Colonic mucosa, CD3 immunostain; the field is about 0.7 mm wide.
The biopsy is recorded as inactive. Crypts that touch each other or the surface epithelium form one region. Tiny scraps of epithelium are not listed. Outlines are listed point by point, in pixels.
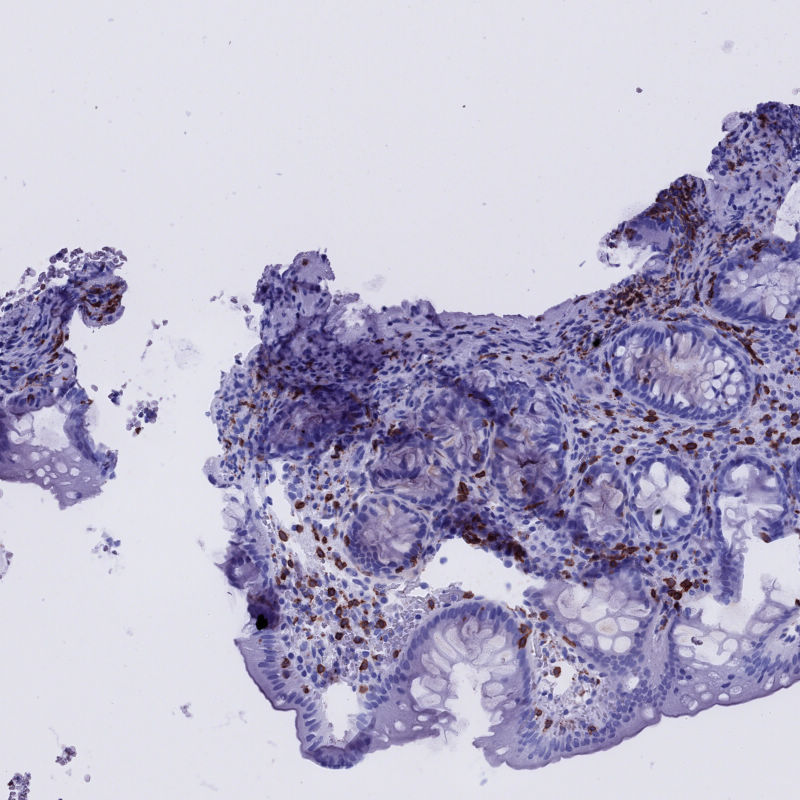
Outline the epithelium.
636,216 624,231 628,246 640,256 639,267 645,274 665,274 670,269 670,253 674,245 668,223 656,215
799,228 788,242 767,239 720,265 706,283 711,311 768,328 790,323 799,310
78,366 58,382 0,392 0,480 47,490 62,511 100,495 116,478 118,451 96,444 89,431 92,401; excluding 17,423 24,418 28,418 31,421 34,417 34,412 39,411 45,406 56,405 58,409 66,415 63,428 69,444 61,449 51,449 47,445 40,443 33,444 32,440 35,437 34,428 31,426 25,430 19,431 17,429
77,311 82,321 88,327 99,328 102,325 109,325 118,320 123,314 125,307 119,304 114,312 103,316 94,314 84,304 80,305
538,381 491,361 423,400 418,423 397,426 369,468 369,482 381,495 366,500 350,524 351,561 379,578 411,568 427,537 415,508 444,503 455,472 476,472 489,455 494,484 508,502 523,508 553,498 565,484 560,414
609,351 622,389 663,414 713,421 736,416 751,402 753,378 740,355 699,327 641,324
221,497 226,505 220,514 231,534 223,570 247,599 247,622 237,642 245,668 273,708 294,713 299,750 321,767 351,768 393,745 448,737 454,721 452,676 459,664 488,674 481,686 491,718 484,750 494,763 516,770 607,751 666,717 747,703 799,682 798,593 775,597 767,590 740,631 707,624 703,610 685,606 658,651 655,609 629,560 619,559 584,573 547,571 543,584 527,592 553,629 607,674 594,707 550,722 539,707 528,626 499,604 478,601 426,621 396,668 359,696 360,710 338,738 321,698 285,658 269,541 254,506 234,491
363,403 354,394 342,389 321,390 307,395 280,411 267,423 263,433 265,449 269,455 277,457 316,447 329,438 358,426 366,416
698,486 682,464 668,457 641,461 630,479 631,490 615,467 596,465 578,489 567,525 570,538 586,550 604,551 617,539 628,511 656,539 677,537 695,517
755,454 738,454 724,464 714,481 715,598 725,606 740,598 747,542 755,537 765,544 783,538 788,528 785,485 777,470
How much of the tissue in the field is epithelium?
About 45%.